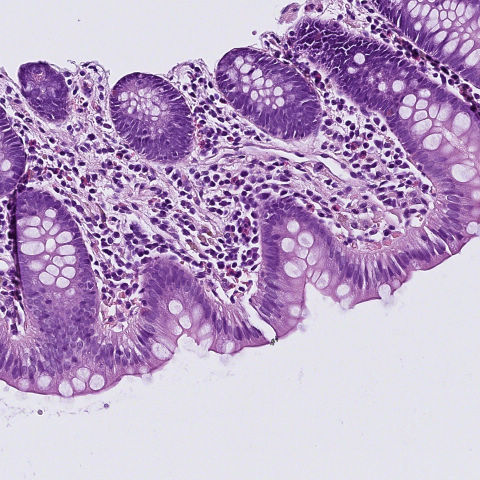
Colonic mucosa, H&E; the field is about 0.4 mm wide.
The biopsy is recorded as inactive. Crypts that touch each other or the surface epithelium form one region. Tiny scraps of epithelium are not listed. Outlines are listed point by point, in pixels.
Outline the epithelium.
0,105 0,197 11,192 20,181 26,168 27,155 10,117
25,64 19,70 18,81 31,108 48,123 56,125 65,121 71,104 70,91 63,76 45,62
124,76 109,97 118,135 148,161 162,165 183,161 193,148 195,129 182,93 158,75 133,72
220,60 215,70 219,90 258,128 286,142 303,141 319,130 318,96 296,70 251,47 236,48
333,19 306,19 297,31 300,43 340,92 386,121 434,185 435,202 420,226 377,252 348,249 291,197 266,204 262,264 250,305 278,339 302,321 308,284 350,306 379,299 384,288 393,293 414,272 459,253 475,236 471,226 479,225 479,109 386,45
373,0 410,40 479,89 479,0
14,200 9,236 29,325 23,336 14,337 0,314 0,380 9,386 65,399 95,395 96,383 119,383 125,376 161,369 183,335 208,342 211,351 222,355 269,343 245,309 214,301 188,271 166,258 145,270 132,324 108,335 101,323 92,258 70,212 39,189 30,188
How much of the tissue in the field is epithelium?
About 55%.